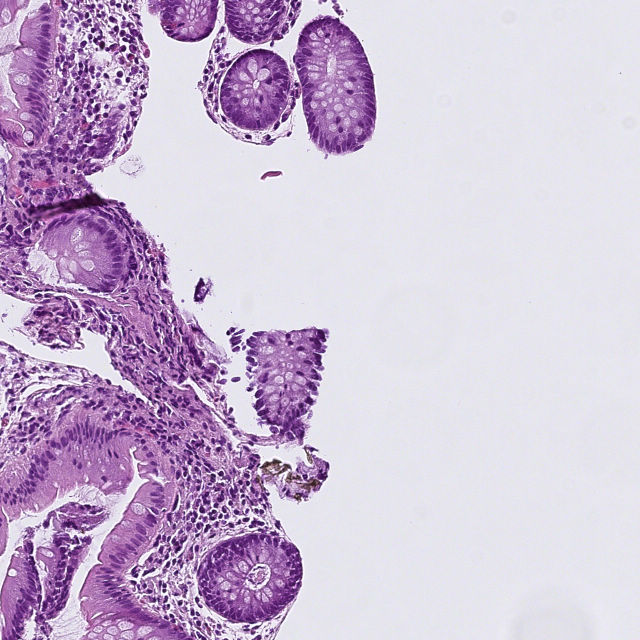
Colonic mucosa, H&E; the field is about 0.6 mm wide.
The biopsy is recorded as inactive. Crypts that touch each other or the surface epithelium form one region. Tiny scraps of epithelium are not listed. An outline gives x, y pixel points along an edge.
Epithelium:
50,2 27,15 16,34 8,74 12,100 0,82 0,139 19,150 36,147 51,121 59,16
0,28 13,22 17,18 17,12 19,10 25,10 28,7 30,0 0,0
117,110 110,112 101,133 87,148 88,153 96,159 110,154 113,150 113,141 121,121 120,113
148,1 150,12 159,18 165,32 180,42 194,43 207,38 218,19 219,0
267,49 251,50 240,56 221,85 221,106 225,114 246,130 267,129 278,119 288,101 291,86 288,66 283,58
224,0 226,24 230,32 245,43 267,38 280,24 286,11 284,0
323,16 303,29 294,61 311,141 325,152 343,155 371,137 377,116 374,75 357,36 338,19
48,221 43,229 41,248 56,263 64,279 94,295 111,292 123,278 126,248 116,232 105,223 83,215 63,215
318,330 261,331 248,340 255,408 266,423 287,433 300,429 317,386 326,340
101,507 71,501 52,510 41,525 54,529 46,545 36,547 35,529 25,530 0,591 0,639 24,639 33,614 42,633 50,633 48,621 66,606 74,574 89,553 89,532 107,519
73,413 51,438 1,475 0,552 6,547 11,522 28,511 43,510 76,487 96,486 107,495 124,492 132,480 135,459 138,475 145,481 103,543 81,590 88,625 83,639 195,639 144,608 128,583 130,568 148,549 173,497 171,469 137,432 100,416
294,545 266,533 250,533 220,543 206,556 198,574 206,605 237,624 253,624 277,615 295,598 302,583 302,559
Epithelium makes up about 40% of the tissue, in 12 regions, 6 cut by the border.